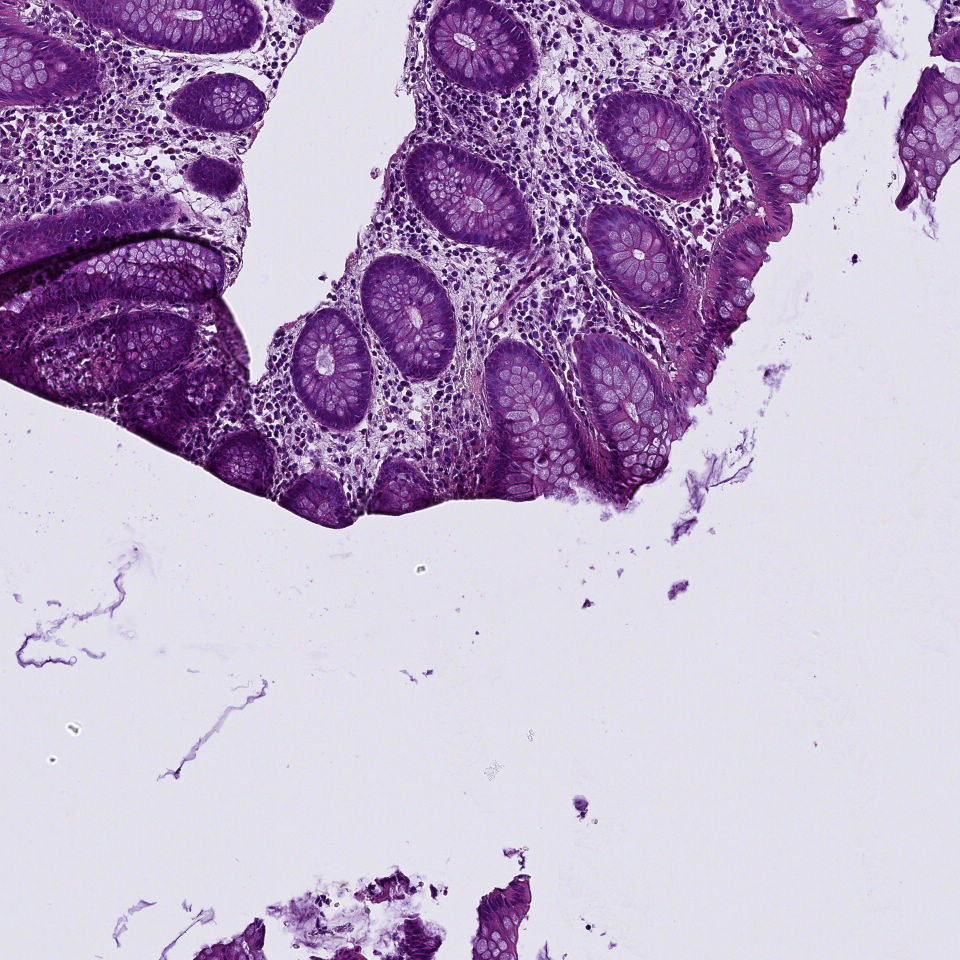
Colon biopsy, H&E, 10×.
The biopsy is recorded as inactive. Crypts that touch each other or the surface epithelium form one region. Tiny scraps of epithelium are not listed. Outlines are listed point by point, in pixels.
Epithelium:
0,0 0,113 99,88 95,61 22,21 20,8 29,0
51,0 93,26 182,54 240,52 263,28 250,0
266,98 244,76 211,74 180,90 172,108 186,124 216,133 238,133 261,120
292,1 296,10 300,14 309,19 319,21 322,20 332,9 334,0
441,5 427,39 432,59 447,77 476,91 514,89 537,69 533,42 504,7 489,0
886,0 778,0 806,37 811,62 801,75 764,75 727,92 723,115 755,184 757,208 718,241 703,294 690,289 655,220 619,205 592,214 586,240 597,266 627,304 664,331 676,373 666,375 614,336 579,341 579,377 603,439 596,451 536,351 503,341 487,358 483,379 491,423 488,497 521,503 579,488 619,508 662,477 672,444 692,424 690,409 707,394 719,350 747,320 767,248 789,233 792,205 818,180 822,148 844,130 855,74 877,44 874,19
575,0 596,20 630,31 663,27 676,11 674,0
608,97 598,111 596,129 614,160 660,195 684,201 701,193 713,159 702,131 687,112 668,99 641,91
935,65 922,73 896,134 905,167 905,183 895,202 900,210 917,198 933,199 959,161 959,83 947,80
959,29 940,37 932,46 930,55 941,55 948,61 959,62
0,219 0,373 65,406 119,399 130,429 167,451 221,408 232,381 212,365 184,371 160,409 140,394 198,339 194,320 169,311 120,313 11,348 31,322 102,302 198,310 219,296 225,257 210,241 165,227 179,209 172,195
191,166 187,174 189,182 195,190 211,197 227,197 240,184 239,173 223,160 204,156
382,256 363,277 364,314 400,371 429,381 447,368 458,333 453,305 430,270 412,258
409,156 408,193 441,233 502,253 528,250 535,234 528,208 494,164 448,143 421,145
325,308 307,319 294,346 290,372 312,417 333,430 347,431 363,420 370,407 374,370 356,324 340,309
230,435 212,453 207,468 226,484 256,495 264,492 271,485 275,473 274,451 265,437 257,432 242,431
282,499 286,509 320,526 340,530 351,524 342,487 332,475 323,470 305,474
387,460 375,481 372,509 385,516 397,517 428,507 434,493 425,477 402,459
424,883 421,881 414,883 402,871 397,870 390,876 377,879 364,890 364,893 376,904 400,902 416,894 423,888
525,875 496,889 482,901 477,910 478,926 471,939 472,959 519,959 519,929 532,900 530,882
265,930 259,924 252,924 230,942 208,947 194,959 260,959 264,952
407,920 402,926 403,939 400,943 400,951 408,959 432,959 442,945 441,939 418,919
Epithelium makes up about 50% of the tissue, in 22 regions, 12 cut by the border.